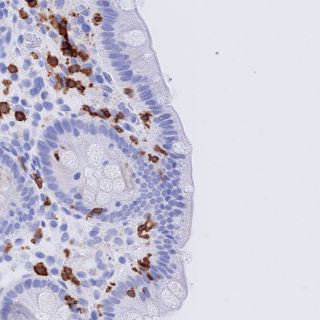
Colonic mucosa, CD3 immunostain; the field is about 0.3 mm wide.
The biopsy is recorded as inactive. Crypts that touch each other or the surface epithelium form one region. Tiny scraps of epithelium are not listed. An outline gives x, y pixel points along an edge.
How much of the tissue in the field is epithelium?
About 55%.
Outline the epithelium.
91,0 104,61 129,99 140,106 153,132 151,149 139,147 113,125 73,116 55,119 45,128 36,156 44,183 59,203 91,221 135,222 145,255 105,294 98,318 161,318 178,311 188,295 184,247 194,207 191,143 171,105 137,0
0,144 0,238 10,238 36,220 40,196 17,160
0,303 0,319 38,319 36,314 42,312 51,319 92,319 66,288 44,276 24,277